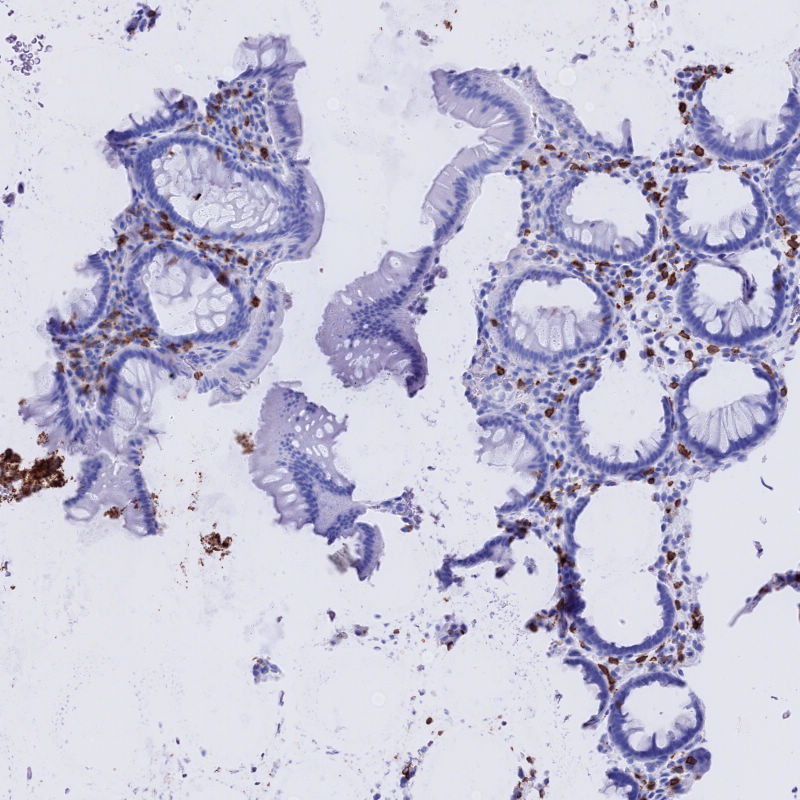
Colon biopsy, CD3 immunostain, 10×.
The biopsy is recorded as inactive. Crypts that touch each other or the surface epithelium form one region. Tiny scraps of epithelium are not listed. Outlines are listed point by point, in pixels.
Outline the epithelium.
197,103 192,96 178,89 159,90 156,97 160,103 152,114 143,116 139,122 134,115 130,114 128,116 130,125 126,128 111,129 106,134 106,142 116,151 144,136 173,129 193,117
266,36 240,47 254,58 240,75 269,84 272,130 289,178 245,167 199,136 174,136 145,148 134,174 173,225 228,244 278,242 283,262 300,261 317,252 325,202 308,169 310,160 297,157 304,127 294,81 302,63 285,38; excluding 171,198 174,196 179,197 182,194 184,194 191,201 191,204 187,208 191,213 193,213 198,209 201,203 204,203 206,205 209,204 218,205 219,217 221,218 230,217 231,219 228,222 216,228 210,227 207,224 200,227 192,219 183,218 174,209 171,204
495,70 438,69 432,74 440,110 484,131 478,145 464,149 440,173 423,209 434,224 432,243 408,253 389,251 374,273 338,293 328,306 318,344 337,378 349,386 388,376 412,395 423,387 427,361 407,320 406,303 466,216 485,176 521,152 532,134 527,107
518,72 518,77 534,97 541,111 560,130 598,150 614,155 628,155 634,152 632,125 629,120 624,120 621,123 620,132 622,137 619,142 607,139 599,130 594,134 590,133 576,116 574,108 564,99 553,96 541,84 533,70 527,69
695,90 695,137 711,153 726,161 755,162 765,159 784,147 799,128 799,98 793,88 788,90 786,100 779,110 778,126 772,137 769,135 770,123 767,120 762,120 755,127 748,125 734,134 725,131 719,118 703,102 702,90 698,87
172,242 159,243 135,258 126,276 130,295 159,330 150,295 164,297 168,306 176,299 186,303 196,281 212,276 199,296 206,300 207,312 192,313 196,330 162,332 160,337 166,345 231,344 247,336 233,360 213,372 195,373 149,350 129,349 110,362 95,414 77,411 58,367 50,373 48,389 22,404 25,419 35,423 51,450 83,458 77,489 64,503 67,519 90,522 104,511 139,539 157,532 157,510 141,466 149,443 159,440 151,424 158,386 184,381 198,394 210,391 213,405 239,401 282,340 284,308 276,290 254,319 240,288 219,265
103,251 88,255 85,262 76,268 76,272 84,278 94,278 94,284 88,291 82,292 72,300 65,313 57,309 53,311 47,322 47,328 55,335 83,333 104,315 111,292 111,278
549,197 545,209 546,223 554,238 568,249 583,252 592,259 629,263 643,258 655,245 657,223 651,213 644,215 647,230 638,232 633,238 620,235 611,222 601,219 575,220 567,208 572,204 575,189 582,184 581,179 566,181
763,196 751,182 741,181 741,185 750,190 752,200 747,208 742,211 735,211 728,219 719,223 718,231 726,231 727,233 723,236 724,241 717,244 708,241 711,232 709,227 699,224 695,227 689,227 686,231 682,228 682,225 690,218 678,208 678,203 687,200 689,197 686,192 688,185 685,181 678,183 669,196 666,215 675,237 689,249 710,254 735,252 744,249 762,228 765,216
798,144 775,171 772,178 772,192 782,211 799,228
497,295 491,320 497,340 506,351 533,365 554,366 594,350 605,341 613,327 613,308 609,298 585,278 582,282 595,295 593,305 598,310 590,310 584,317 568,306 541,306 534,319 525,311 512,309 513,300 525,282 545,281 547,287 552,288 571,278 556,269 527,270 507,281
593,376 570,395 564,431 572,450 591,471 610,475 626,475 645,471 667,451 673,438 672,409 668,396 663,394 660,397 663,414 659,422 663,425 663,429 651,443 645,440 639,441 633,451 632,460 623,461 620,458 621,449 617,445 610,448 609,454 602,452 594,454 591,452 591,445 586,441 590,430 585,420 580,417 581,396 593,389 602,374
688,370 678,384 674,397 679,436 698,457 723,460 752,449 776,425 779,392 772,375 755,369 754,376 768,386 764,393 748,395 727,406 721,406 711,411 706,420 700,423 697,420 699,414 690,399 690,389 710,370 705,367
681,283 678,309 693,332 709,343 743,346 768,336 782,323 786,291 778,271 771,274 765,291 771,299 767,310 752,307 758,284 733,263 702,258; excluding 695,269 701,264 736,271 741,279 740,296 722,305 709,299 702,301 699,293 700,283 697,281 698,274
277,386 265,399 255,436 253,480 271,498 279,524 310,526 329,545 353,539 352,550 345,545 329,558 339,571 352,569 363,579 383,554 384,541 377,527 358,520 368,505 353,499 355,485 335,466 333,447 344,427 304,394
485,417 478,422 480,446 478,453 492,456 498,453 503,455 515,453 516,458 512,464 514,472 534,481 533,487 524,493 512,487 508,491 508,499 497,509 501,513 519,513 527,509 542,492 549,478 546,448 520,421 505,416
581,501 567,515 564,543 558,560 559,591 563,595 563,610 580,640 605,657 630,658 651,652 670,637 677,619 674,598 670,589 663,582 659,581 655,584 657,592 655,604 661,609 660,626 654,633 648,634 638,643 618,645 615,641 609,641 601,636 597,627 588,617 582,615 587,606 586,600 582,597 583,584 586,579 577,567 576,555 582,549 582,546 576,540 575,532 576,523 588,502
511,537 501,535 492,538 480,549 468,556 448,555 440,569 435,573 435,578 440,587 447,591 455,584 457,579 454,572 455,568 468,569 485,562 499,563 503,561 511,549
567,658 563,662 563,666 567,669 579,670 583,682 598,702 596,712 582,723 584,727 587,727 598,721 605,712 608,701 607,683 597,667 589,660 581,657
664,672 654,672 632,679 617,694 611,707 609,719 611,737 621,751 637,759 666,758 676,754 704,727 702,704 691,692 683,706 686,712 674,720 669,730 646,734 644,728 636,723 625,706 634,690 654,683 661,687 679,689 686,687 683,681
707,748 698,747 688,752 684,760 684,765 689,772 693,774 703,774 710,769 712,758 711,753
606,772 605,780 600,790 603,795 609,797 615,794 624,799 640,798 642,788 640,783 632,775 620,769 611,769
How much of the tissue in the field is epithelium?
About 50%.